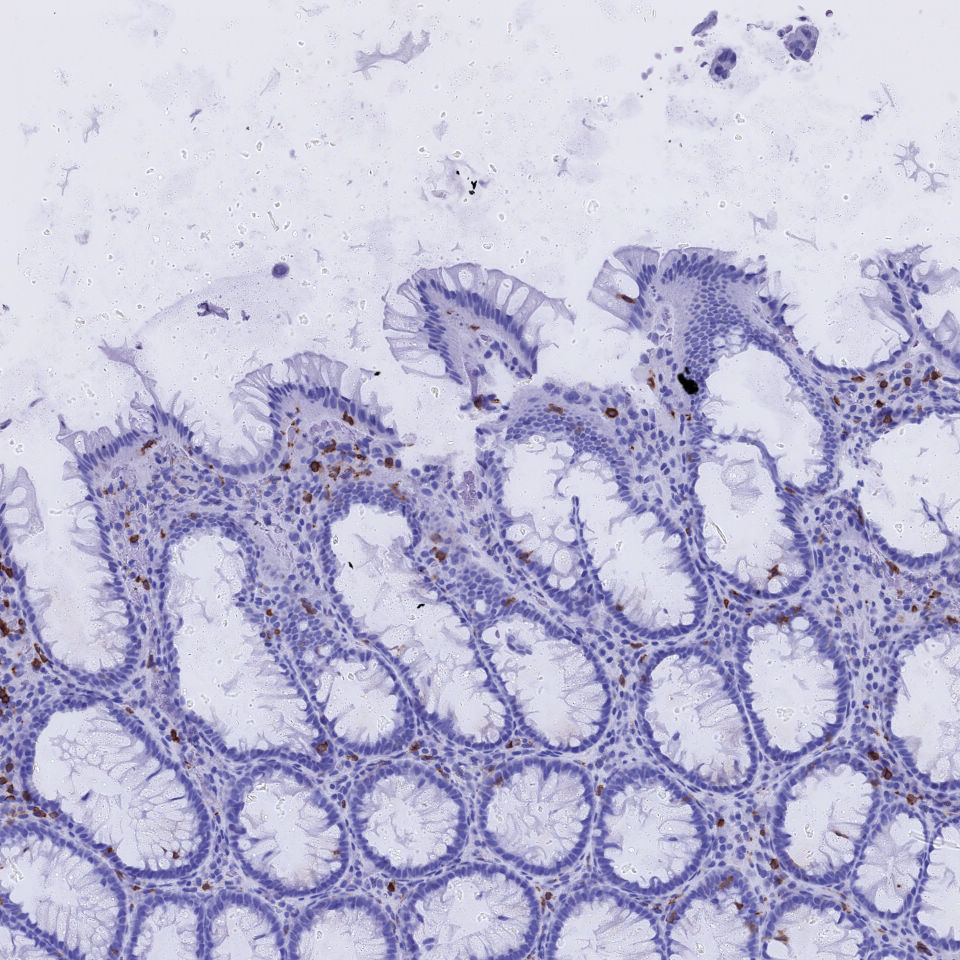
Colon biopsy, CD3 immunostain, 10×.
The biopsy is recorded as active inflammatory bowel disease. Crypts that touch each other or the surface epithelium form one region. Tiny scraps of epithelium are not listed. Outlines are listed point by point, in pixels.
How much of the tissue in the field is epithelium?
About 60%.
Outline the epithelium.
728,47 719,51 711,64 710,73 717,80 725,79 737,60 737,55
802,14 798,18 801,23 795,28 787,25 780,28 776,34 783,41 784,47 792,59 808,62 817,46 819,32 808,22 808,17
621,246 612,255 621,266 606,259 588,298 627,335 645,333 663,308 673,310 685,489 698,553 755,598 794,595 813,573 805,519 840,473 844,437 834,401 781,339 817,371 860,381 896,367 919,334 959,375 959,322 947,310 933,326 925,300 959,288 959,270 923,259 920,244 863,260 860,275 875,284 859,297 868,318 897,341 886,341 865,366 822,361 816,346 801,346 797,322 787,320 800,303 781,293 781,273 768,272 764,255 737,263 735,251; excluding 703,464 714,463 721,467 720,479 730,495 743,505 762,495 761,489 753,483 759,474 757,469 767,472 779,504 776,521 788,532 776,540 778,554 762,574 744,569 738,560 724,564 711,557 721,552 724,541 716,524 706,517 706,504 701,501 696,490 701,477 699,469; excluding 718,452 721,446 730,445 734,442 749,445 758,450 755,457 738,458 734,456 730,459 726,452 721,455; excluding 722,357 732,358 752,346 783,366 783,380 789,388 786,402 803,405 819,425 810,444 818,453 804,461 808,479 801,485 794,481 794,474 781,469 779,460 785,455 772,454 758,430 740,430 736,424 730,432 723,427 714,430 713,409 725,401 711,392 708,379 719,370
372,371 361,367 354,380 347,380 346,362 305,350 283,360 281,376 275,375 271,362 247,372 230,395 246,444 224,445 200,418 190,416 193,403 178,403 179,392 163,404 148,373 140,379 144,392 112,417 115,431 107,425 91,431 60,426 58,440 70,454 63,479 77,479 85,491 72,505 71,542 102,573 92,586 92,602 98,613 95,638 104,655 92,668 54,648 58,642 46,619 53,596 30,583 30,566 14,548 44,527 36,487 23,467 12,475 1,470 3,566 17,586 32,634 54,666 100,693 45,704 19,737 16,755 24,798 72,831 82,845 34,822 0,826 0,871 25,858 31,863 40,858 43,875 60,868 77,895 73,907 56,906 45,898 30,911 11,898 13,888 0,878 0,959 117,959 122,950 126,959 148,959 163,929 172,930 188,959 232,959 218,949 235,927 248,937 253,959 310,959 307,942 318,925 331,920 368,933 374,947 369,959 399,959 392,922 380,905 364,896 335,897 306,907 285,939 274,908 245,892 224,890 213,897 161,892 138,905 126,942 127,897 115,873 144,879 185,875 207,857 211,827 192,780 139,721 104,694 118,694 138,671 143,641 113,552 102,482 118,466 171,440 204,466 240,480 258,478 281,459 289,423 309,415 336,419 400,443 396,422 385,422 393,407 382,404 375,393 366,399 362,394; excluding 54,715 92,711 94,714 88,719 90,727 85,733 88,736 95,733 110,735 110,753 94,741 87,745 65,734 57,739 57,744 71,759 95,767 120,786 126,786 130,794 128,807 137,812 139,820 146,821 158,814 168,825 168,839 142,852 135,864 128,864 118,853 121,842 97,820 99,797 93,788 76,800 76,809 71,811 63,808 66,798 61,793 49,798 38,788 35,781 37,745
384,305 382,327 391,331 389,349 405,364 403,372 458,389 468,374 453,318 505,340 536,375 540,353 553,343 542,338 545,323 535,313 542,306 557,316 565,311 558,298 515,275 469,261 419,269
523,386 474,431 506,549 573,615 594,619 601,605 648,639 695,629 707,587 679,523 637,492 622,433 583,392; excluding 572,470 593,473 603,484 615,484 614,492 607,499 623,504 625,508 609,520 610,529 615,524 621,525 627,518 634,524 647,514 652,516 653,522 642,530 642,536 646,540 655,533 663,534 660,540 669,558 665,570 670,575 679,574 686,581 685,609 672,611 657,606 648,613 636,592 630,592 627,586 615,580 604,581 600,576 602,569 616,555 612,551 600,563 594,558 595,548 591,548 590,543 596,538 585,535 592,531 587,519 580,516 580,497 573,495 569,498 559,489; excluding 517,445 530,446 536,442 540,450 545,451 549,443 555,444 552,457 562,465 549,471 555,475 552,496 557,500 569,499 570,509 565,518 559,516 549,523 537,523 531,510 518,515 513,513 513,507 507,501 505,484 510,482
167,525 155,569 161,705 233,762 281,756 327,770 332,741 386,755 411,741 416,715 476,750 501,747 518,726 580,753 607,728 610,681 587,644 481,564 439,504 385,475 344,479 319,511 327,593 365,647 344,644 310,601 291,602 278,632 294,668 254,605 260,578 286,577 272,537 190,507; excluding 457,669 460,676 465,672 468,673 467,677 470,681 472,694 481,698 484,694 488,694 490,700 484,703 487,709 484,717 485,723 476,732 465,732 459,724 455,708 448,703 445,705 441,703 442,690 448,683 454,681 453,673; excluding 340,662 349,667 353,664 361,666 354,671 353,676 367,684 367,691 377,690 388,698 395,698 390,728 383,732 379,731 373,736 364,727 356,730 346,727 342,734 336,729 347,715 344,710 336,710 331,717 327,715 333,704 335,679 343,676; excluding 541,642 547,643 553,651 554,662 563,664 572,661 576,664 573,674 566,680 568,684 563,693 563,700 569,707 568,717 572,726 568,731 552,736 537,725 532,717 533,712 529,709 531,698 521,697 523,690 518,687 517,682 519,674 526,667 524,664 520,665 515,658 532,656 535,645; excluding 184,542 208,536 235,544 227,549 220,541 233,577 218,574 228,585 227,610 236,608 241,624 248,624 252,633 242,636 252,647 244,664 264,681 263,708 271,712 278,701 291,706 273,725 275,739 259,733 252,743 239,737 229,742 233,730 216,714 207,719 191,708 183,694 177,641 185,622 182,609 191,602 186,597 188,579 172,563 181,559; excluding 353,507 358,506 362,513 365,507 404,520 407,532 395,537 386,551 388,569 408,578 404,594 418,609 449,612 440,628 445,645 451,647 444,659 439,652 430,654 414,625 407,629 402,642 388,645 383,637 392,630 391,626 373,628 365,614 353,614 355,606 337,587 344,566 332,546 333,526 346,519
864,518 870,541 889,560 903,568 922,572 950,560 952,570 948,578 953,587 959,591 959,530 950,529 945,520 946,515 956,504 954,502 946,504 944,493 939,496 936,505 922,498 917,511 923,516 922,523 924,525 934,523 937,528 936,535 945,537 942,546 934,551 916,554 910,549 903,549 890,544 882,534 883,526 872,518 866,516
959,404 945,404 940,400 933,400 930,403 912,407 900,413 897,417 897,422 900,426 905,424 917,424 929,419 933,415 942,422 944,428 949,426 950,433 955,435 955,422 959,420
814,612 792,606 748,620 735,645 736,679 698,644 653,653 638,678 636,712 657,757 689,782 731,794 755,777 757,741 779,762 829,742 845,721 851,681; excluding 665,660 670,661 670,667 680,671 679,678 692,686 701,697 693,707 699,722 702,723 717,711 724,712 719,721 723,730 718,749 721,760 696,761 689,765 686,762 687,753 681,747 680,732 670,732 660,720 658,712 650,709 656,698 656,690 665,680 660,676 655,678 653,673; excluding 779,634 785,636 790,649 781,660 792,662 806,657 820,665 824,675 818,687 831,695 823,699 828,708 812,725 820,733 808,730 807,739 799,734 794,739 795,749 783,748 772,741 773,735 761,714 764,710 754,708 761,695 751,687 754,679 745,668 746,664 753,665 753,648
941,616 924,620 907,633 892,651 888,659 888,679 883,696 881,722 887,739 905,766 925,786 935,791 959,790 959,763 954,758 956,754 959,754 959,743 951,750 940,753 921,765 919,753 923,741 913,735 898,735 892,726 893,718 898,713 899,696 906,698 910,696 902,675 902,669 907,663 905,659 910,656 915,657 919,646 928,651 928,640 943,645 944,649 937,656 940,661 944,661 959,646 959,620 950,616
258,765 224,792 233,855 246,875 281,897 331,887 350,859 337,809 303,772 279,762; excluding 255,791 268,790 280,797 294,797 301,803 298,815 306,824 303,831 307,837 320,843 311,853 314,865 306,875 295,874 289,879 277,873 273,859 279,853 276,837 272,832 261,830 260,822 247,810
411,761 370,773 354,786 349,803 363,855 398,879 441,867 467,838 467,806 456,785; excluding 387,801 400,798 427,823 431,821 433,815 441,815 437,821 439,826 435,832 434,844 426,853 424,860 415,863 410,855 405,859 398,859 394,864 390,853 381,853 375,842 370,843 370,834 373,833 377,838 378,829 382,825 376,818 373,820 371,818 383,809
479,786 478,826 487,845 537,876 571,867 595,827 594,854 604,876 641,895 660,896 686,882 710,846 695,799 648,764 618,769 598,803 587,772 568,761 518,759; excluding 675,810 677,813 667,820 670,828 658,838 660,844 670,848 669,852 663,854 661,865 664,876 653,874 634,879 622,876 615,867 613,855 620,857 623,854 623,830 614,829 613,826 629,811 636,811 647,820 658,805
793,773 771,810 774,851 785,868 818,886 846,881 865,911 882,920 908,915 927,944 959,951 953,928 940,934 919,916 937,910 927,901 936,890 930,884 956,883 932,854 949,844 951,828 959,840 959,815 930,823 903,802 885,803 874,771 848,753 826,754; excluding 860,774 864,778 861,784 869,786 861,797 866,797 868,801 864,800 855,808 855,816 849,820 841,820 831,811 818,854 804,864 798,862 791,854 793,836 786,827 790,804 803,798 809,779 820,782 837,777 847,769 853,776
535,891 514,872 487,863 421,885 400,910 410,959 522,959 540,929; excluding 458,884 469,883 478,891 478,900 495,901 495,907 490,910 487,928 477,935 480,942 478,947 470,936 466,937 459,947 451,939 443,942 433,918 437,912 450,910 455,898 454,889
545,959 568,959 559,948 565,936 565,924 588,911 604,910 609,918 594,932 597,936 611,930 621,931 625,927 636,927 644,934 643,948 627,954 624,959 695,957 696,952 688,939 696,933 702,919 720,922 736,936 730,943 731,950 717,959 789,959 771,955 769,945 774,941 787,948 790,946 788,931 798,923 798,914 806,921 820,920 843,932 826,947 836,959 920,959 896,947 878,948 869,927 842,902 821,895 795,894 770,913 762,930 760,908 751,885 733,868 707,875 676,904 663,927 648,909 619,891 606,887 577,891 560,904 550,927